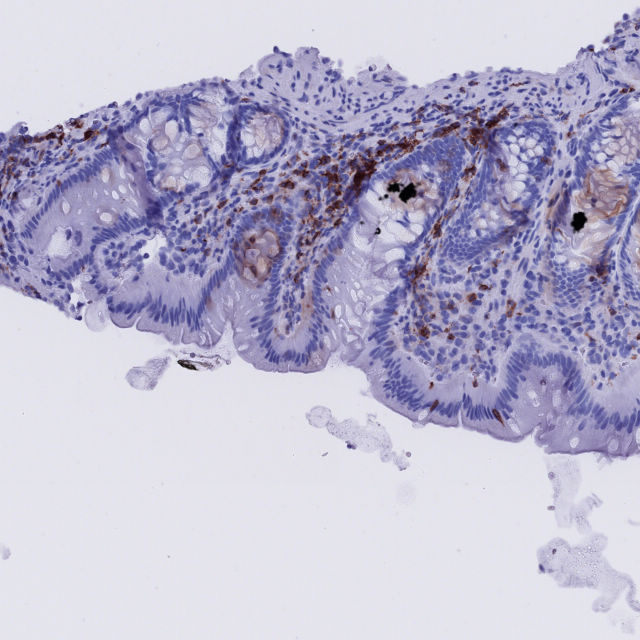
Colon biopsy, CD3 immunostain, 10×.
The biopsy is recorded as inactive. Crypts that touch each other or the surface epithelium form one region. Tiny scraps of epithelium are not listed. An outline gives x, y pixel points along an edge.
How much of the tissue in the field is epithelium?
About 50%.
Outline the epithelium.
(17, 229) (22, 264) (45, 273) (50, 288) (72, 291) (78, 282) (88, 308) (119, 328) (204, 351) (229, 336) (237, 354) (264, 372) (315, 373) (337, 359) (365, 376) (378, 402) (419, 426) (506, 442) (532, 437) (553, 453) (639, 454) (639, 359) (599, 390) (558, 340) (530, 331) (496, 382) (464, 373) (432, 380) (402, 350) (395, 327) (412, 292) (412, 259) (465, 163) (455, 135) (360, 183) (319, 254) (290, 335) (279, 327) (280, 273) (296, 219) (281, 206) (246, 215) (205, 281) (144, 268) (120, 282) (99, 267) (102, 245) (154, 223) (174, 202) (228, 188) (239, 164) (265, 163) (286, 145) (284, 112) (223, 79) (157, 92) (87, 162) (57, 179)
(548, 123) (519, 120) (489, 133) (479, 173) (442, 240) (442, 260) (469, 263) (506, 245) (528, 224) (557, 146)
(639, 89) (589, 130) (547, 221) (538, 254) (545, 292) (559, 309) (574, 311) (597, 294) (619, 236) (621, 281) (639, 303)